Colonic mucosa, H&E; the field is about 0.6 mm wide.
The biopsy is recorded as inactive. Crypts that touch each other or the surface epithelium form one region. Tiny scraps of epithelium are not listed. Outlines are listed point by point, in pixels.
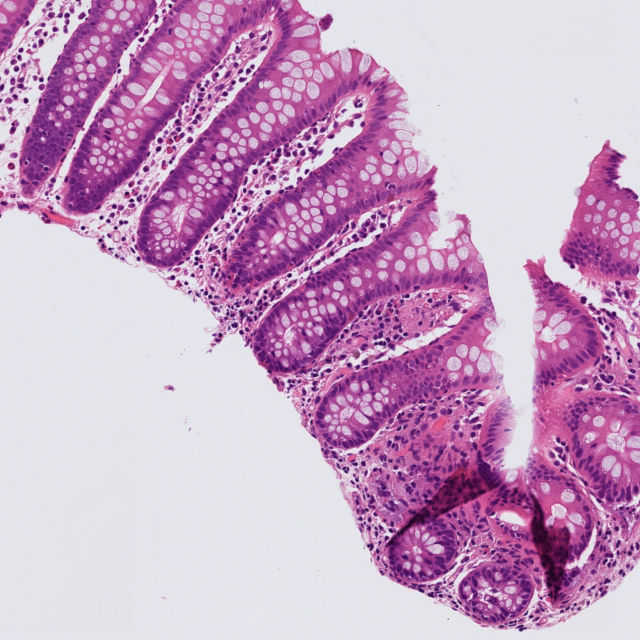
Epithelium:
(40, 0) (0, 0) (0, 62)
(163, 0) (92, 2) (86, 21) (58, 58) (27, 129) (19, 161) (24, 196) (32, 199) (41, 192) (111, 81) (123, 53)
(179, 0) (83, 138) (66, 180) (64, 208) (81, 216) (97, 211) (140, 168) (151, 143) (243, 33) (271, 25) (274, 43) (252, 80) (144, 208) (137, 240) (141, 255) (161, 269) (184, 261) (235, 201) (253, 165) (343, 100) (364, 96) (360, 134) (258, 212) (239, 236) (220, 280) (239, 292) (257, 288) (302, 264) (369, 210) (408, 199) (409, 207) (373, 243) (311, 276) (276, 304) (254, 333) (253, 353) (268, 372) (298, 374) (371, 304) (420, 290) (457, 290) (472, 304) (450, 331) (332, 386) (315, 413) (319, 437) (351, 450) (409, 405) (496, 387) (501, 377) (487, 348) (497, 320) (488, 275) (467, 228) (446, 247) (430, 244) (437, 230) (436, 170) (425, 169) (419, 153) (399, 136) (396, 125) (406, 112) (403, 89) (368, 54) (354, 48) (325, 52) (321, 34) (330, 25) (318, 23) (298, 0)
(606, 144) (580, 189) (561, 258) (587, 278) (631, 281) (639, 274) (639, 203) (618, 182) (624, 156)
(532, 263) (528, 273) (540, 316) (533, 391) (542, 421) (563, 439) (574, 468) (600, 502) (630, 503) (639, 495) (639, 403) (613, 393) (559, 394) (598, 359) (603, 339) (567, 286)
(428, 509) (405, 514) (400, 529) (386, 546) (388, 569) (398, 582) (418, 584) (435, 580) (447, 572) (458, 553) (455, 531) (439, 514)
(503, 394) (486, 411) (476, 451) (485, 511) (500, 534) (537, 550) (550, 596) (561, 601) (579, 573) (572, 563) (589, 546) (598, 516) (580, 486) (542, 456) (512, 471) (505, 467) (516, 413)
(521, 566) (487, 562) (473, 570) (458, 587) (458, 596) (468, 614) (484, 625) (496, 625) (520, 616) (535, 591) (530, 576)
Epithelium makes up about 60% of the tissue, in 8 regions, 5 cut by the border.